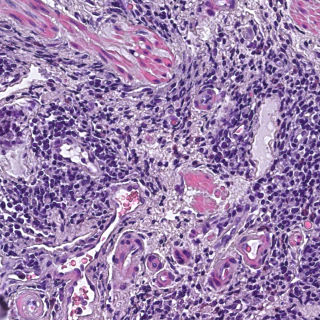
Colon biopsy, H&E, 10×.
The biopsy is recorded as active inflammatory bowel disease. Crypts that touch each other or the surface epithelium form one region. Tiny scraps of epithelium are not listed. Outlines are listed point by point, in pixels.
There is no epithelium in this field.